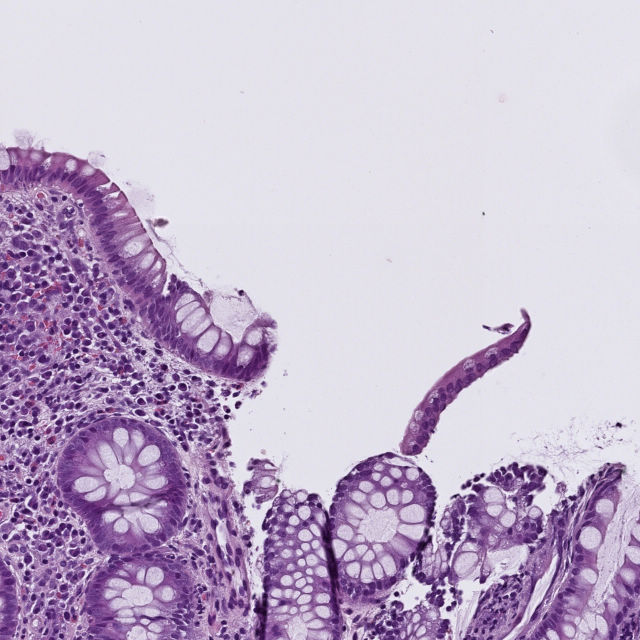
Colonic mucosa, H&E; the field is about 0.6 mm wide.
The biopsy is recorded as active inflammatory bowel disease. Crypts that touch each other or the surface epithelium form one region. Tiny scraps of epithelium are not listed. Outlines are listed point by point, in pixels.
Epithelium makes up about 50% of the tissue, in 6 regions, 5 cut by the border.
Epithelium:
(4, 150) (0, 194) (60, 189) (79, 200) (97, 252) (151, 338) (215, 376) (248, 382) (265, 371) (275, 321) (252, 319) (236, 340) (216, 322) (204, 298) (168, 271) (127, 197) (104, 172) (64, 152) (31, 146)
(528, 320) (450, 370) (415, 410) (399, 449) (359, 464) (340, 481) (328, 507) (305, 489) (281, 489) (268, 460) (251, 464) (245, 492) (260, 505) (272, 502) (255, 639) (342, 639) (343, 606) (375, 603) (408, 568) (431, 588) (427, 602) (396, 614) (382, 639) (452, 639) (441, 589) (455, 590) (462, 580) (485, 584) (496, 575) (500, 551) (529, 550) (542, 540) (543, 510) (534, 503) (545, 487) (541, 467) (504, 466) (469, 495) (454, 494) (439, 523) (440, 541) (433, 534) (438, 495) (415, 462) (460, 393) (522, 348) (532, 328)
(97, 421) (71, 440) (57, 467) (65, 500) (110, 555) (85, 592) (85, 639) (198, 639) (192, 575) (162, 549) (187, 509) (179, 454) (133, 418)
(617, 467) (601, 472) (600, 481) (574, 531) (567, 578) (548, 613) (528, 639) (616, 639) (624, 620) (637, 606) (639, 536) (633, 531) (629, 533) (627, 549) (610, 588) (602, 593) (602, 601) (595, 603) (601, 577) (600, 550) (623, 499) (624, 474)
(554, 510) (550, 514) (550, 520) (557, 534) (557, 554) (561, 557) (564, 552) (564, 541) (569, 526) (565, 515) (559, 510)
(0, 553) (0, 639) (15, 639) (19, 616) (17, 581)